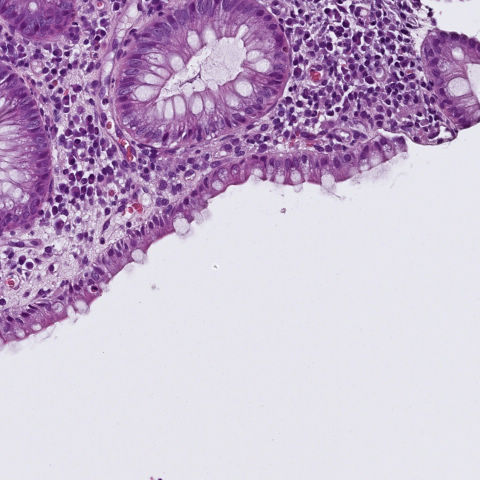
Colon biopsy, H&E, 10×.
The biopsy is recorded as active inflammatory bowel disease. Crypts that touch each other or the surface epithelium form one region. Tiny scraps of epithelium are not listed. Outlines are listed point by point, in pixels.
Epithelium:
0,59 0,232 26,231 52,183 52,146 33,95
0,0 0,16 10,27 39,42 60,36 77,11 77,0
262,4 188,0 144,24 116,69 119,125 148,144 183,147 262,118 281,96 291,63 284,34; excluding 240,40 244,56 239,63 239,72 234,78 215,88 207,86 189,94 180,92 164,95 169,82 182,73 192,58 208,45 209,33 216,41
437,31 421,46 426,73 445,114 462,129 479,123 479,99 470,68 479,67 479,41 463,33
405,140 402,137 382,137 336,153 308,150 257,153 219,164 194,185 188,194 146,216 102,250 86,268 63,281 51,294 0,311 0,349 26,340 67,319 71,314 86,313 129,264 140,262 153,244 177,230 179,222 193,222 214,198 223,194 230,186 240,186 251,179 282,187 296,187 304,183 320,186 327,179 335,184 391,161 406,150
Epithelium makes up about 45% of the tissue, in 5 regions, 5 cut by the border.